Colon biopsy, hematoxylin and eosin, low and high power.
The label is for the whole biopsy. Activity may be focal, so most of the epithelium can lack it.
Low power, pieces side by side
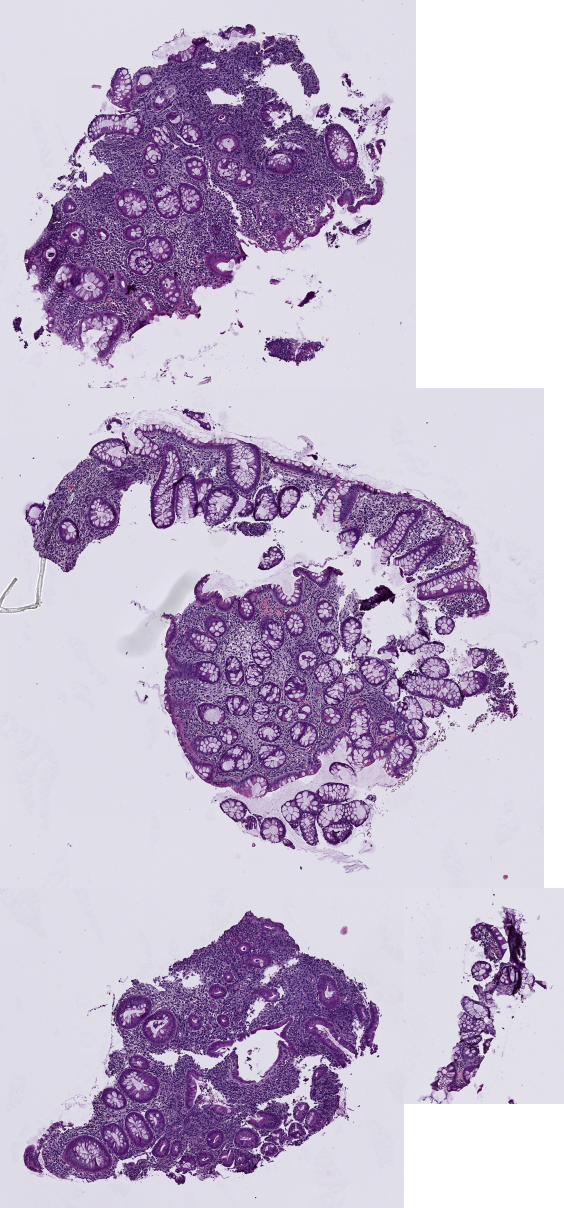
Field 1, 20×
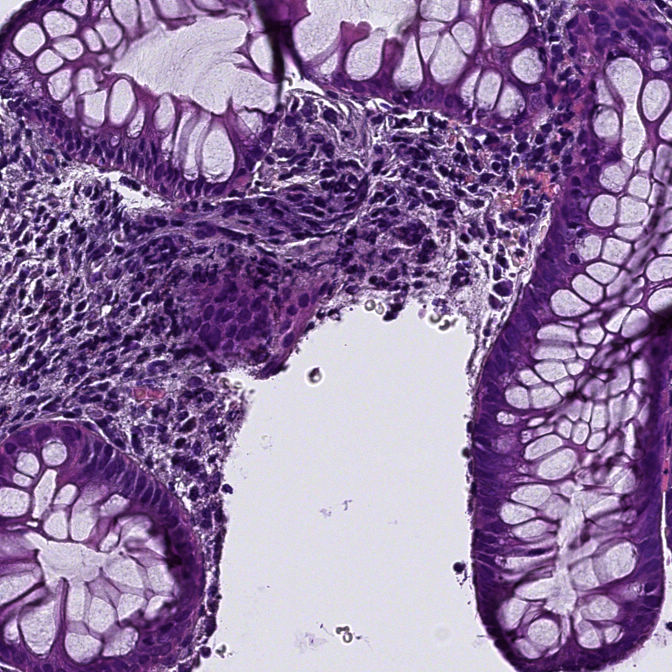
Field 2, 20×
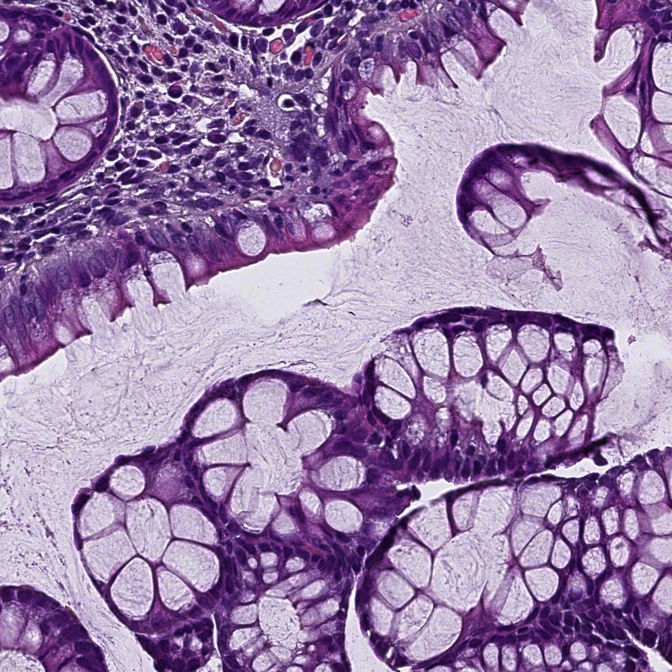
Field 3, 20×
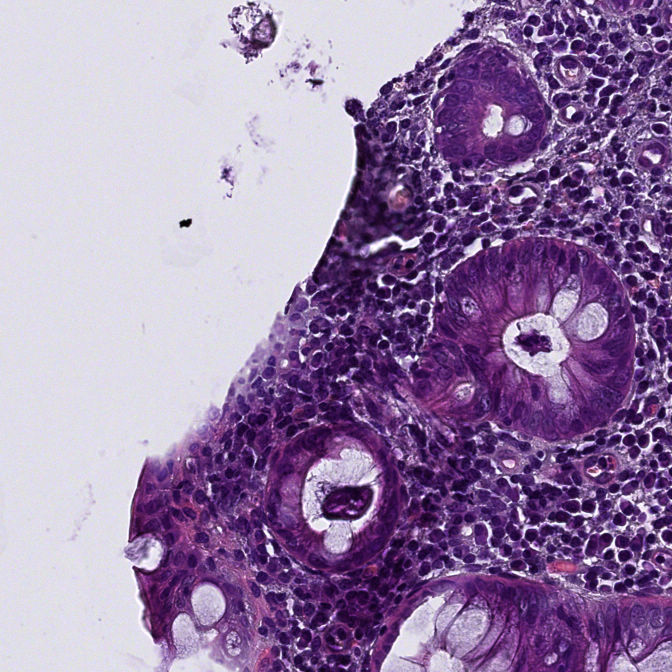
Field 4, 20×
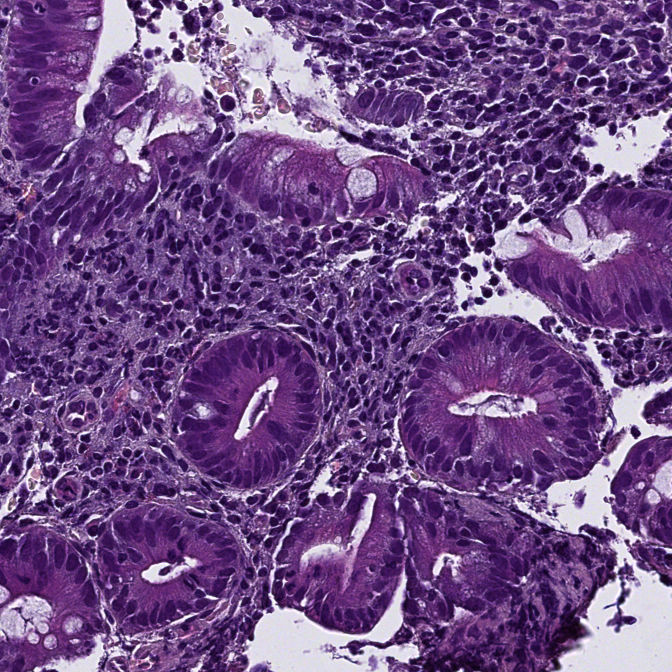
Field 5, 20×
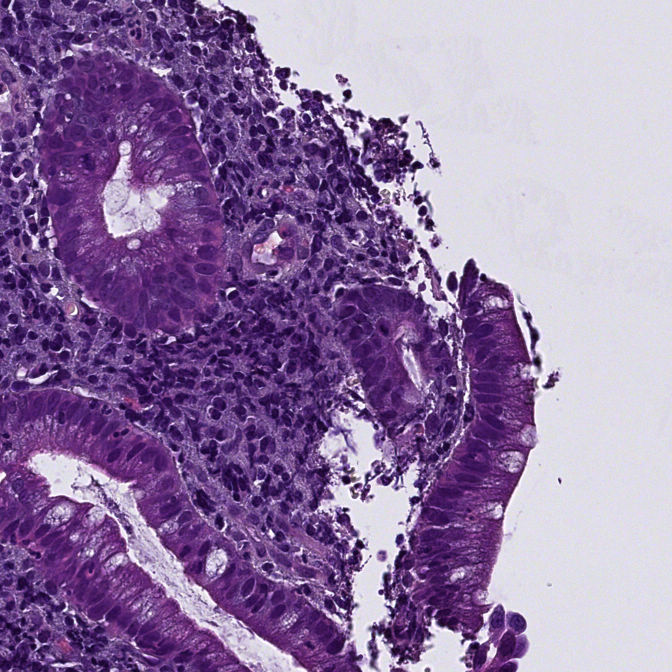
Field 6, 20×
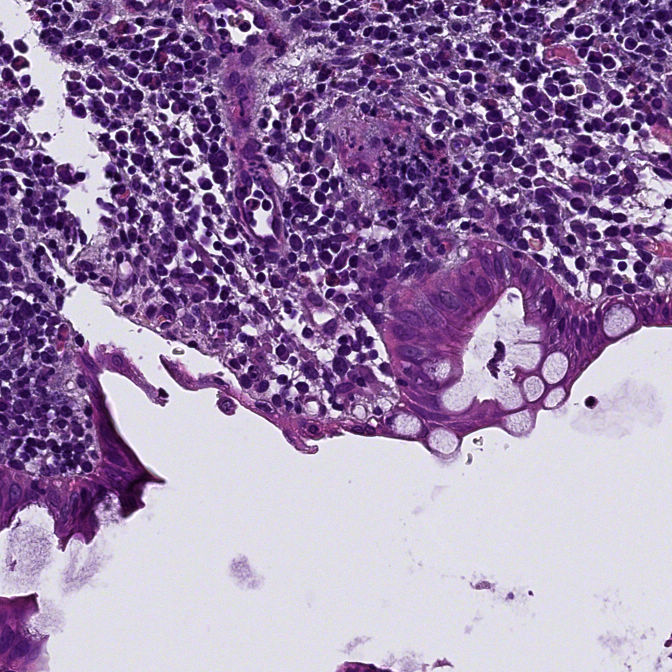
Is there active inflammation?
Active colitis: neutrophils are present within the epithelium.